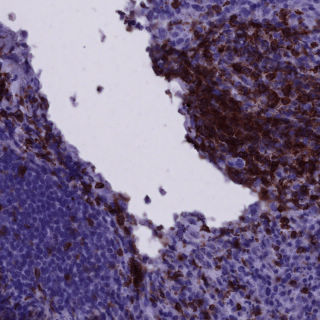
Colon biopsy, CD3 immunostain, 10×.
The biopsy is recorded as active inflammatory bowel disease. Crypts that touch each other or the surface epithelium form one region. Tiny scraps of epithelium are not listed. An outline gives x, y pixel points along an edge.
There is no epithelium in this field.